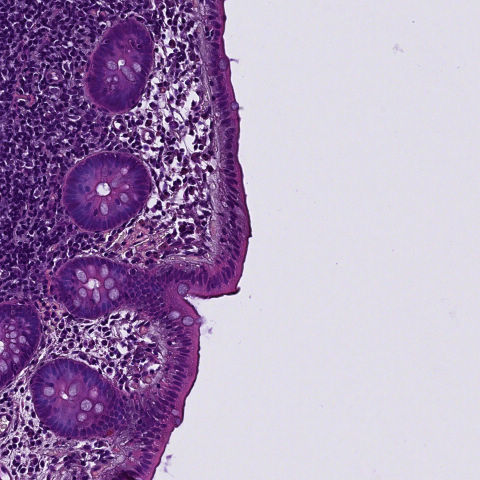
Colon biopsy, H&E, 10×.
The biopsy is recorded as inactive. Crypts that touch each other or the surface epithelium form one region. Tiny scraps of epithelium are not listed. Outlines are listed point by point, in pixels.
Epithelium makes up about 40% of the tissue, in 4 regions, 2 cut by the border.
Epithelium:
226,0 198,0 219,150 210,189 215,220 209,257 172,260 153,268 102,256 81,257 67,264 53,282 58,302 75,317 94,320 132,311 152,325 164,346 156,381 139,391 123,392 98,371 66,357 43,364 32,378 32,402 44,426 71,441 116,441 120,460 99,479 154,477 172,433 182,423 199,369 202,323 194,302 232,292 244,272 253,231 239,159 240,107 224,38
133,20 121,22 104,37 86,79 90,97 101,107 115,113 127,111 137,104 155,61 154,46 148,32
132,155 102,152 83,161 71,172 66,181 63,202 69,216 78,226 102,233 116,228 143,210 153,185 146,167
27,304 0,306 0,390 26,367 41,339 40,316